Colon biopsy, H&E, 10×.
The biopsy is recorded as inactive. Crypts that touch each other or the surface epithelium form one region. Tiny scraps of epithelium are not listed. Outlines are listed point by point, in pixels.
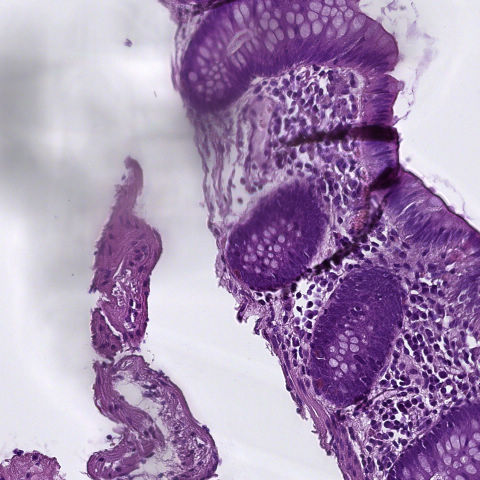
Epithelium:
181,0 213,5 179,70 180,92 198,114 222,112 255,79 290,69 350,69 362,79 368,196 407,244 433,256 452,279 465,321 479,338 479,231 401,163 394,105 403,88 396,77 403,57 394,37 362,9 363,0
313,184 287,183 263,196 240,219 226,250 227,263 239,282 268,292 303,276 324,241 330,219
380,267 362,267 347,276 314,331 309,374 317,392 339,407 369,396 403,322 406,293
479,401 442,415 399,458 387,479 479,479
Epithelium makes up about 30% of the tissue, in 4 regions, 2 cut by the border.